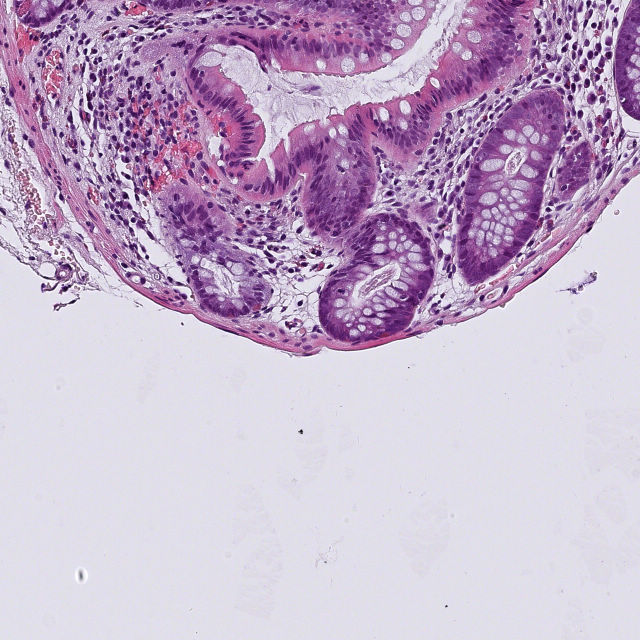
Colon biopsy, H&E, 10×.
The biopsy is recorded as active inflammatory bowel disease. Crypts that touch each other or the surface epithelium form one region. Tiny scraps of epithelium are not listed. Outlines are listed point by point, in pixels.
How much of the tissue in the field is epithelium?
About 40%.
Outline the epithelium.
13,9 22,23 39,28 54,21 73,0 12,0
112,0 162,13 254,4 344,24 344,37 245,26 214,31 187,55 184,81 200,106 226,127 224,166 239,192 266,201 301,185 308,227 340,260 318,301 326,332 356,350 396,339 426,297 436,267 429,240 417,224 394,213 363,219 377,184 372,145 409,158 428,144 447,111 511,79 526,61 537,0 470,0 420,89 387,101 357,103 324,122 303,122 262,159 266,127 223,71 229,49 250,53 264,71 341,78 365,74 404,55 439,0
551,91 518,102 489,132 471,165 457,232 457,262 471,284 497,274 537,229 566,121 563,102
632,0 617,37 612,72 620,104 639,121 639,0
166,187 159,197 160,217 200,303 227,319 266,305 271,287 253,258 232,245 232,225 222,209 190,186
586,144 579,145 566,159 558,182 562,193 567,197 576,193 589,182 593,154